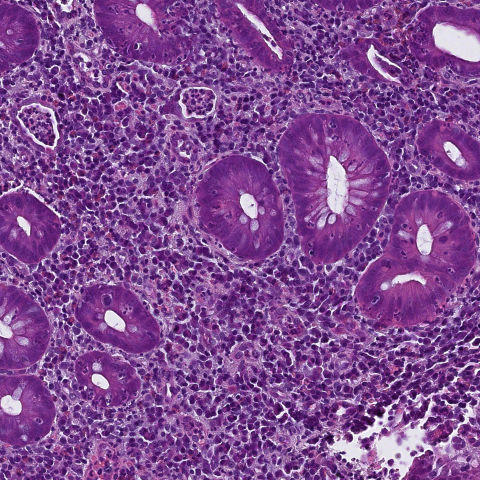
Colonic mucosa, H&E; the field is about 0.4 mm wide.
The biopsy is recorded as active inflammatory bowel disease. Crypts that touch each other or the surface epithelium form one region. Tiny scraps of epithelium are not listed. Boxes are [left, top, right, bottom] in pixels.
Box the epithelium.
[0, 0, 40, 73]
[94, 0, 186, 64]
[218, 0, 294, 72]
[279, 113, 391, 263]
[312, 0, 383, 13]
[348, 39, 377, 76]
[411, 5, 479, 78]
[418, 121, 479, 180]
[0, 193, 61, 263]
[197, 155, 286, 260]
[357, 192, 477, 328]
[0, 375, 55, 446]
[0, 283, 52, 370]
[75, 352, 140, 407]
[76, 284, 161, 354]
[407, 455, 479, 479]
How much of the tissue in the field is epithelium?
About 30%.